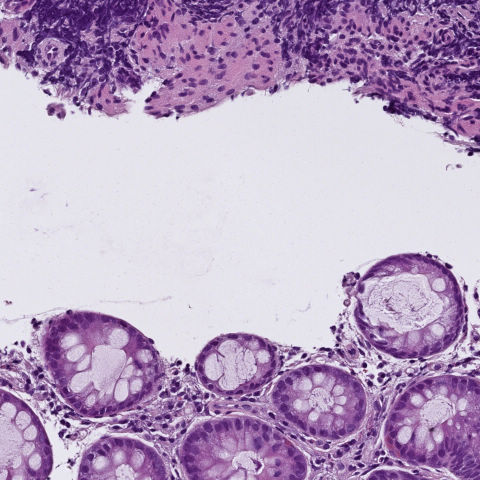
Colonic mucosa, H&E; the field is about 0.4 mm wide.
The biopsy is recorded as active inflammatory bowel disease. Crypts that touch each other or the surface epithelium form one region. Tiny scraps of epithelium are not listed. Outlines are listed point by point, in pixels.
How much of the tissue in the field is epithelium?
About 35%.
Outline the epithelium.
46,330 43,355 56,387 86,417 99,419 126,411 153,394 164,367 159,353 120,318 71,311; excluding 122,338 123,341 118,346 118,349 123,354 123,362 118,367 117,374 109,382 103,383 100,386 92,380 81,387 77,386 77,378 89,374 93,370 96,350 99,347 110,346 115,335
267,339 248,333 213,339 196,361 203,385 228,398 261,389 273,378 278,365 276,349
276,384 271,396 275,409 308,435 337,441 353,434 365,416 367,397 361,383 337,367 311,364 289,371
373,266 359,282 354,311 368,342 400,360 449,348 467,313 450,269 432,256 390,256; excluding 368,310 373,306 372,296 378,286 400,276 423,277 441,302 436,318 409,330 399,330 380,319 374,321
413,383 386,421 388,449 419,466 447,469 459,479 479,479 479,381 443,375
0,388 0,414 12,408 10,423 20,439 15,455 0,465 0,479 47,479 54,453 44,425 26,402
78,479 168,479 163,460 152,448 120,436 103,436 83,454
180,452 189,479 304,479 306,458 287,438 247,416 199,424
367,479 433,479 422,474 411,474 402,470 379,470